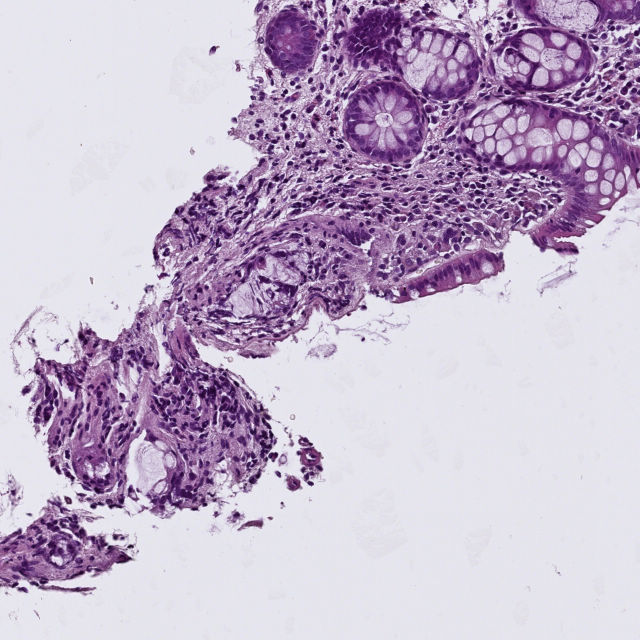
Colon biopsy, H&E, 10×.
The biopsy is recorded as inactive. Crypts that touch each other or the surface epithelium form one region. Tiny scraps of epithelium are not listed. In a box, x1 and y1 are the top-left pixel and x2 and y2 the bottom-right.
Epithelium:
x1=265 y1=9 x2=319 y2=77
x1=343 y1=81 x2=426 y2=164
x1=344 y1=9 x2=482 y2=101
x1=460 y1=97 x2=639 y2=255
x1=488 y1=0 x2=639 y2=93
x1=210 y1=247 x2=315 y2=324
x1=326 y1=221 x2=373 y2=246
x1=394 y1=249 x2=504 y2=304
x1=146 y1=431 x2=186 y2=512
Epithelium makes up about 25% of the tissue, in 9 regions, 2 cut by the border.